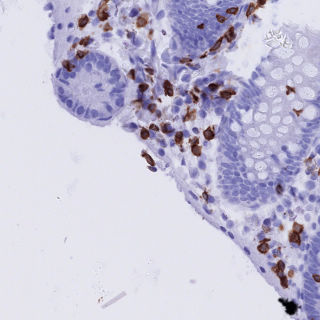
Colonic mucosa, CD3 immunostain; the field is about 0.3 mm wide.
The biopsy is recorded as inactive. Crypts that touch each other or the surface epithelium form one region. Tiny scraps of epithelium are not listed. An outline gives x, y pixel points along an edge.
Epithelium makes up about 45% of the tissue, in 4 regions, 3 cut by the border.
Epithelium:
81,49 56,70 52,91 61,108 71,116 92,125 107,125 126,109 129,81 111,55
159,57 164,62 184,62 217,49 248,0 166,0 171,35
319,30 288,25 283,44 220,114 216,187 230,206 265,207 301,174 319,134
319,221 309,245 300,286 295,293 303,319 319,319